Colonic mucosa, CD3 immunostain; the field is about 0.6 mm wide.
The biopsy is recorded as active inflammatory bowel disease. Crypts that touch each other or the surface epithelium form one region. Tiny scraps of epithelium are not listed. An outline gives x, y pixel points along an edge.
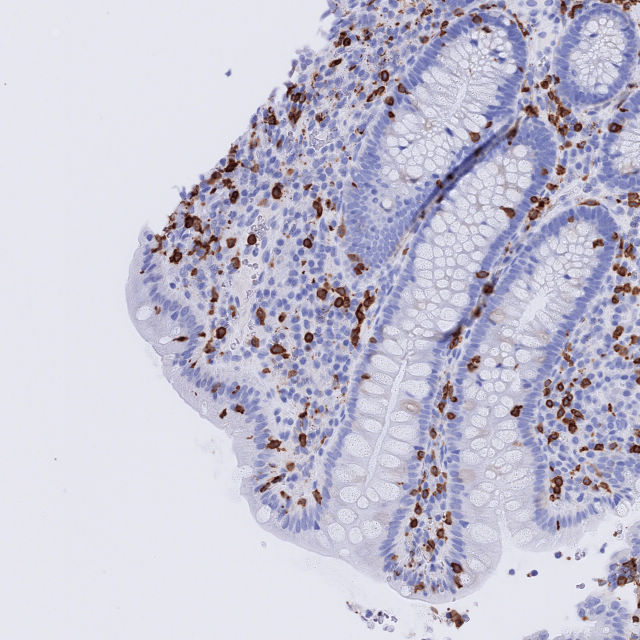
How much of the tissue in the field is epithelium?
About 55%.
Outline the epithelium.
(493, 12) (469, 14) (431, 41) (384, 100) (351, 171) (338, 235) (352, 274) (381, 269) (413, 239) (310, 498) (280, 487) (267, 397) (252, 375) (205, 358) (207, 326) (169, 280) (164, 244) (148, 227) (125, 286) (129, 317) (166, 380) (225, 431) (237, 466) (250, 469) (240, 494) (255, 521) (431, 605) (464, 597) (495, 570) (499, 521) (529, 547) (575, 545) (607, 510) (619, 517) (639, 497) (639, 455) (603, 455) (591, 467) (601, 492) (557, 506) (537, 434) (549, 380) (614, 266) (618, 221) (599, 203) (570, 207) (487, 283) (559, 160) (545, 122) (517, 119) (529, 44); excluding (405, 361) (407, 363) (404, 371) (403, 379) (401, 382) (402, 383) (405, 383) (406, 382) (411, 382) (412, 381) (418, 381) (419, 382) (419, 385) (418, 386) (421, 388) (422, 385) (424, 384) (426, 386) (426, 390) (425, 391) (422, 390) (421, 391) (421, 394) (420, 395) (417, 395) (415, 393) (413, 393) (410, 388) (404, 388) (402, 386) (399, 389) (399, 391) (396, 396) (396, 403) (393, 409) (391, 411) (389, 411) (388, 410) (388, 406) (392, 396) (391, 390) (393, 386) (393, 383) (395, 381) (395, 379) (399, 373) (399, 371) (403, 362); excluding (477, 318) (478, 321) (456, 365) (451, 394) (448, 398) (448, 409) (444, 415) (443, 466) (448, 476) (445, 549) (438, 564) (424, 567) (405, 558) (401, 549) (401, 539) (404, 527) (413, 513) (420, 494) (421, 469) (436, 433) (437, 395) (443, 380) (444, 368) (449, 355) (459, 343) (462, 335) (472, 321); excluding (550, 294) (551, 298) (546, 304) (545, 310) (539, 310) (539, 313) (535, 314) (533, 320) (529, 321) (524, 327) (521, 327) (520, 319) (526, 306) (533, 299) (534, 295) (540, 289) (543, 289) (547, 294)
(614, 5) (605, 3) (582, 14) (557, 46) (556, 88) (574, 105) (597, 106) (611, 101) (635, 70) (639, 51) (636, 24)
(639, 92) (608, 123) (600, 155) (601, 177) (620, 190) (639, 190)
(633, 615) (620, 597) (591, 593) (576, 606) (576, 615) (582, 622) (594, 623) (588, 633) (572, 631) (550, 639) (548, 631) (542, 629) (523, 639) (630, 639)
(639, 519) (625, 534) (627, 546) (614, 551) (609, 557) (608, 566) (612, 572) (618, 569) (629, 569) (639, 562)